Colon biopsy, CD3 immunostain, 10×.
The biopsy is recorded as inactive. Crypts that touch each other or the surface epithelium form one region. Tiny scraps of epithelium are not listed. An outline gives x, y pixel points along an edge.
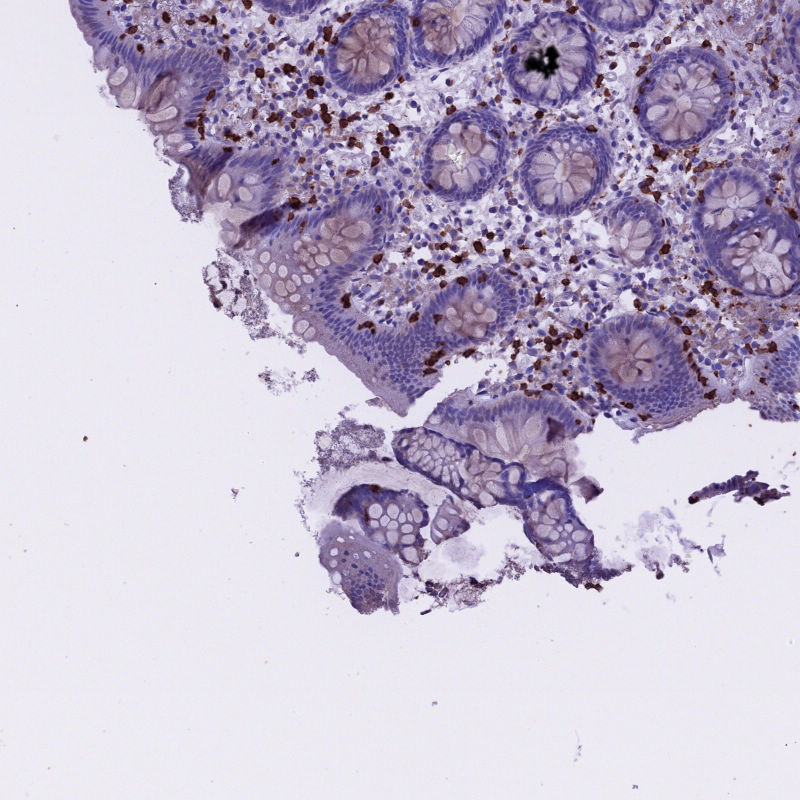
Epithelium makes up about 50% of the tissue, in 15 regions, 8 cut by the border.
Epithelium:
68,0 116,101 139,112 165,156 187,171 197,197 222,210 228,252 292,317 300,340 322,346 392,411 406,417 435,386 441,362 488,343 517,314 516,287 485,269 449,283 410,323 389,327 368,319 346,289 382,244 394,218 389,196 367,184 315,213 285,203 288,167 281,155 219,146 201,134 207,110 232,78 229,56 206,47 147,48 126,34 108,0
255,0 264,8 286,16 301,15 332,0
326,66 341,90 371,96 401,76 412,50 434,65 481,53 508,0 417,0 412,10 388,0 367,4 332,39
490,109 473,108 447,118 426,142 422,179 442,199 477,202 500,178 507,160 506,128
547,11 513,39 504,71 512,91 527,102 562,106 591,89 599,71 595,35 579,19
592,126 556,126 529,143 520,167 521,182 541,213 550,217 577,213 608,183 614,155 608,140
577,0 585,15 598,27 615,34 632,33 643,28 655,16 662,0
700,46 665,54 638,86 633,111 644,131 661,144 698,144 729,118 735,96 730,68
799,11 791,23 787,34 789,59 799,75
629,197 610,208 603,224 610,237 610,254 633,268 648,265 659,250 664,221 649,202
720,173 694,204 694,226 711,265 746,295 778,300 799,289 798,226 776,210 754,174
799,144 789,166 789,186 794,202 799,209
592,337 588,351 592,375 648,430 673,428 737,398 749,402 764,420 799,421 795,399 799,392 799,338 795,327 761,344 741,387 705,377 674,331 646,315 619,315
587,416 544,391 485,400 469,386 456,388 421,426 395,430 390,443 409,474 450,494 431,517 416,494 374,484 350,489 335,507 345,523 334,521 319,542 332,582 359,614 383,609 398,615 404,568 424,556 421,531 428,528 436,546 464,534 472,524 465,503 514,508 527,537 573,587 621,576 622,569 601,561 594,532 573,502 575,495 586,504 603,490 575,459 575,440 594,431
783,494 779,493 775,489 769,490 766,483 756,482 755,477 757,472 749,471 745,476 737,475 724,483 713,483 701,491 694,492 688,498 688,501 690,503 695,503 701,498 736,489 738,491 735,495 737,501 744,496 752,496 759,504 762,505 769,500 779,498